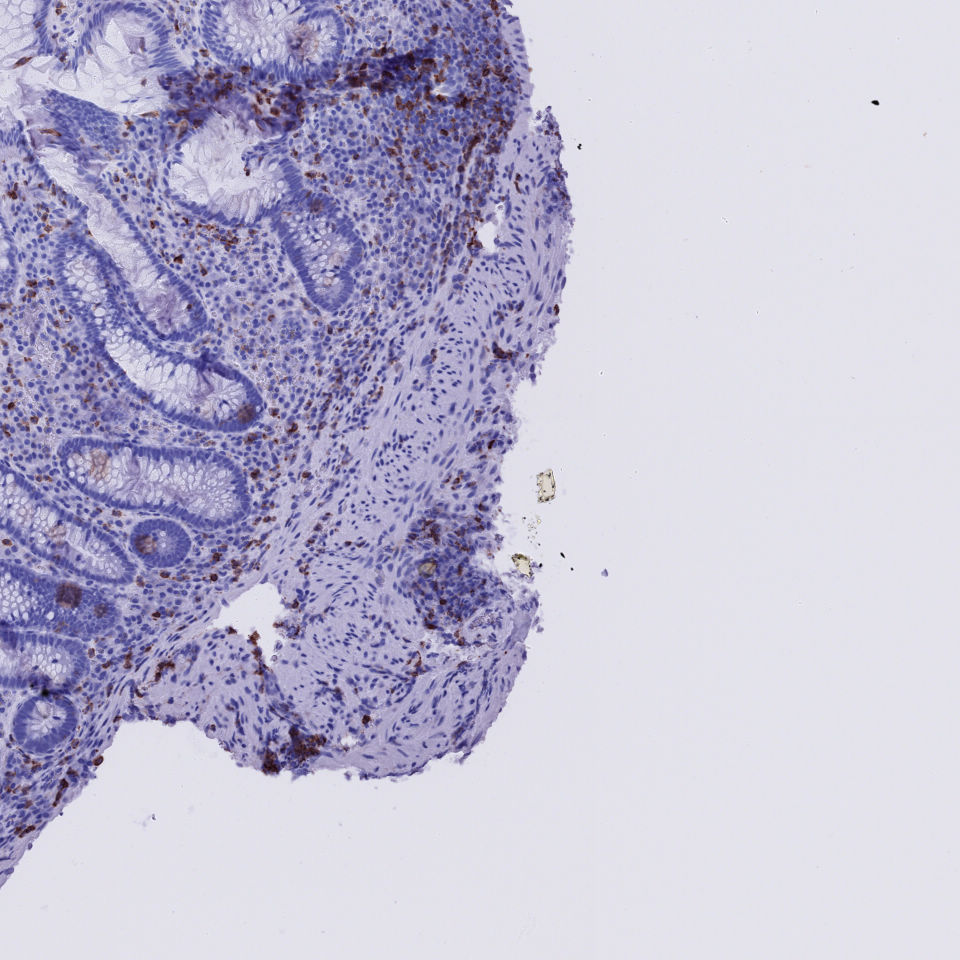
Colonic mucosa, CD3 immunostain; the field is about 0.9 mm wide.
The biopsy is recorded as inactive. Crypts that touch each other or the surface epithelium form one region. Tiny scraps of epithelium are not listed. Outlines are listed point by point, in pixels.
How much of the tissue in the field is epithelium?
About 30%.
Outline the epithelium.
20,80 15,102 0,109 0,175 10,167 25,170 57,201 57,213 69,219 56,240 52,266 57,288 95,355 128,393 167,419 221,433 252,427 264,403 244,374 209,356 186,356 154,343 120,301 122,292 142,322 168,342 190,342 209,327 196,293 165,264 103,176 123,143 121,116
0,0 15,24 15,41 23,45 0,59 0,71 47,72 54,84 66,76 77,81 88,60 106,70 103,51 111,46 107,30 113,22 127,51 118,61 121,74 136,79 139,97 157,104 178,127 161,173 163,195 225,226 268,227 317,305 332,312 348,302 363,240 332,197 307,185 287,141 293,120 268,114 229,87 203,88 182,58 171,26 145,4 104,5 78,39 60,43 51,31 53,0; excluding 256,140 258,144 251,146 240,158 244,177 247,180 254,181 254,185 239,193 228,193 222,188 215,192 211,192 209,188 209,170 214,165 224,161 239,144
206,0 201,34 231,69 265,85 315,87 335,78 347,39 344,20 316,6 342,0
0,188 0,299 5,297 9,297 14,293 19,280 19,263 18,262 18,247 3,212 2,200 0,196
0,458 2,531 77,577 112,587 132,582 138,566 112,536 50,500
57,447 68,482 115,509 158,511 200,530 217,530 243,520 252,505 245,473 222,453 70,438
0,560 0,688 40,691 20,707 12,731 25,750 43,754 60,747 79,722 72,696 89,658 71,637 106,633 120,612 100,591
133,529 130,544 138,557 151,567 175,567 191,548 186,532 171,520 149,519